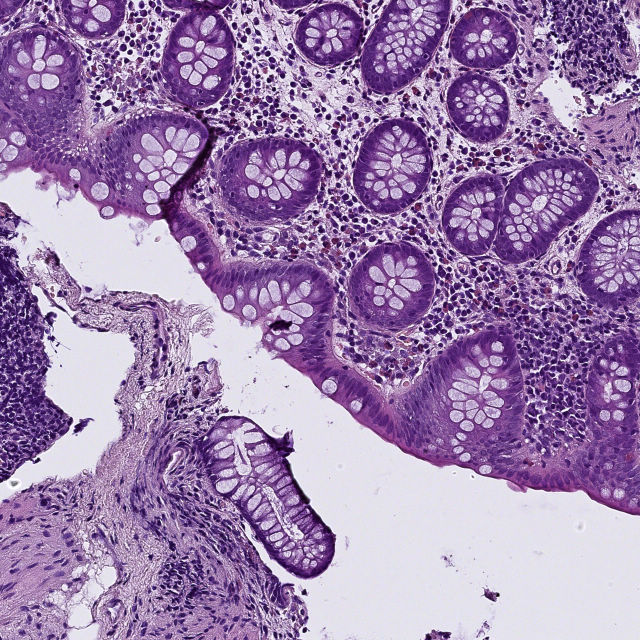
Colon biopsy, H&E, 10×.
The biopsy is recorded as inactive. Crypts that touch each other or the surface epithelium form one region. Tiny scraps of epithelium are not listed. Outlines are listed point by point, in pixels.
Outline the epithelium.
0,42 1,173 30,169 52,178 108,220 163,220 224,311 259,326 268,351 405,453 520,489 582,491 639,517 639,338 632,331 609,339 589,371 591,441 550,465 524,454 524,378 514,342 500,329 457,341 410,387 387,396 335,355 335,291 326,274 306,262 227,258 188,211 186,192 216,139 182,114 155,112 88,138 81,126 85,89 76,47 42,29
61,0 66,23 90,40 111,36 120,27 126,13 125,0
163,0 169,7 187,12 165,48 165,84 184,106 194,110 210,106 229,87 236,43 222,15 233,0
345,4 331,2 319,6 298,25 296,43 315,64 337,65 352,58 359,49 365,27 361,17
405,119 387,120 377,126 365,139 354,167 353,184 357,195 371,211 387,216 406,209 422,195 430,181 434,162 426,136 419,127
453,0 392,0 364,48 361,74 366,85 389,94 418,78 445,34
461,75 447,93 449,115 467,139 480,144 494,142 505,132 511,114 506,90 484,75
471,10 451,35 450,50 453,56 461,63 477,69 493,70 504,66 518,47 516,31 496,10
303,142 269,137 237,144 220,164 223,203 259,224 302,212 313,201 322,175 319,157
406,242 376,247 350,277 350,304 371,327 402,330 414,324 433,299 433,269 421,251
595,173 557,158 525,167 508,184 488,174 469,178 446,201 443,231 470,256 494,253 509,264 539,258 589,210 599,188
639,208 602,220 581,247 576,277 598,305 619,309 639,298
220,418 193,444 211,489 285,570 305,580 318,577 333,560 336,538 294,476 287,443 246,416
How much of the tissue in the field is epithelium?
About 40%.